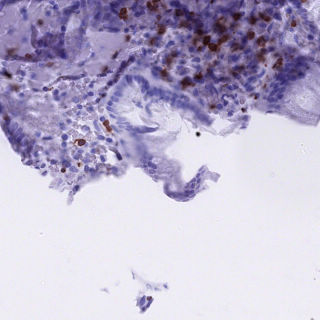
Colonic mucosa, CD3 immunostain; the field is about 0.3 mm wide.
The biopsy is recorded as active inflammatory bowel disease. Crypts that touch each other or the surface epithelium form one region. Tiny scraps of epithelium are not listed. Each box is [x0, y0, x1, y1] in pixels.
Epithelium:
[0, 102, 37, 168]
[106, 71, 220, 201]
[258, 51, 319, 125]
[290, 0, 319, 41]
Epithelium makes up about 25% of the tissue, in 4 regions, 3 cut by the border.